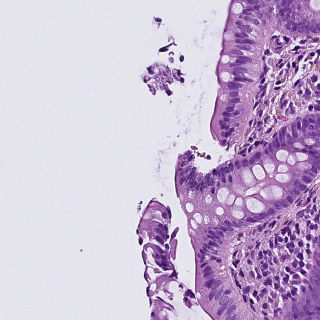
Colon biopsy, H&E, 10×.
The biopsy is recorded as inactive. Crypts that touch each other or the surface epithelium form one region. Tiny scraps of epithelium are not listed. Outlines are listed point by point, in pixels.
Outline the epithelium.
(319, 113) (300, 117) (254, 153) (209, 172) (199, 170) (189, 151) (178, 157) (175, 191) (195, 264) (194, 288) (183, 296) (186, 307) (201, 307) (211, 319) (262, 319) (241, 303) (226, 272) (231, 245) (247, 227) (289, 209) (316, 179)
(319, 0) (231, 0) (215, 69) (218, 92) (210, 122) (211, 133) (222, 146) (232, 145) (244, 133) (266, 38) (273, 33) (297, 38) (319, 35)
(152, 199) (139, 218) (135, 233) (137, 242) (142, 247) (140, 252) (144, 265) (142, 276) (146, 283) (145, 295) (151, 307) (150, 319) (170, 319) (169, 314) (174, 313) (176, 309) (172, 302) (174, 297) (167, 289) (167, 285) (178, 279) (174, 261) (179, 228) (170, 229) (172, 218) (170, 207)
(319, 235) (307, 287) (280, 319) (319, 319)
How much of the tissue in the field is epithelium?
About 55%.